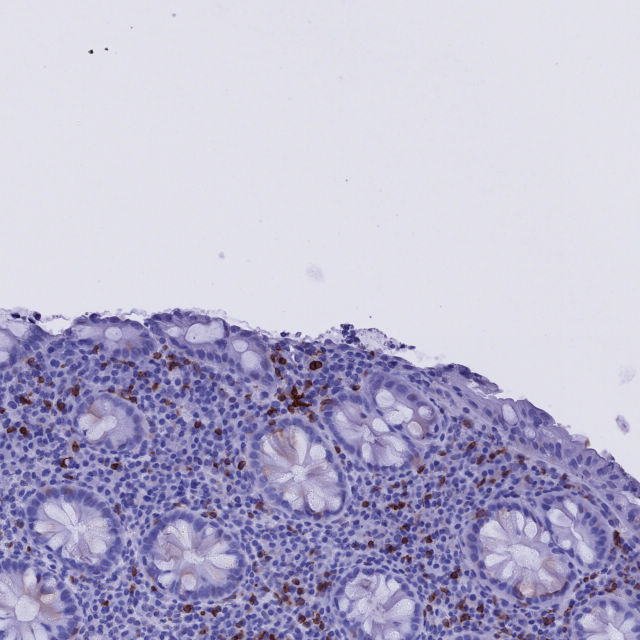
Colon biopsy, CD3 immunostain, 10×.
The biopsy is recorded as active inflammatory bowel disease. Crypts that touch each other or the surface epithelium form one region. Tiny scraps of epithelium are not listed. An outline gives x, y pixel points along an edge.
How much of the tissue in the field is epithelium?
About 40%.
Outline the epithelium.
32,317 12,313 8,320 0,323 0,372 24,360 44,343 46,333
68,331 79,345 115,359 139,360 158,345 167,344 191,357 232,369 246,384 271,387 276,383 269,348 261,336 192,310 158,313 146,324 92,315 79,318
328,396 321,405 328,430 342,448 374,473 395,474 411,469 425,446 440,433 440,417 433,404 401,379 387,374 372,378 360,393
458,390 462,401 517,448 557,465 600,493 639,538 639,484 616,462 533,404 499,397 486,381 474,380
38,493 27,507 31,544 79,572 109,571 124,545 124,534 107,503 78,488
88,395 73,415 73,428 81,441 112,452 124,452 145,439 143,419 127,402 108,393
264,426 249,448 251,475 264,494 298,518 328,520 348,504 347,480 321,435 299,418
569,493 545,497 535,508 494,501 477,515 465,545 494,589 524,605 541,605 564,596 580,570 607,563 612,542 606,522
0,561 0,639 70,639 77,633 80,611 68,585 34,563
155,522 140,555 156,586 185,600 218,598 235,590 246,564 233,534 188,512 173,512
340,581 333,608 351,637 416,639 422,606 402,578 382,568 358,567
574,618 575,639 639,639 639,616 614,598 595,600 582,607